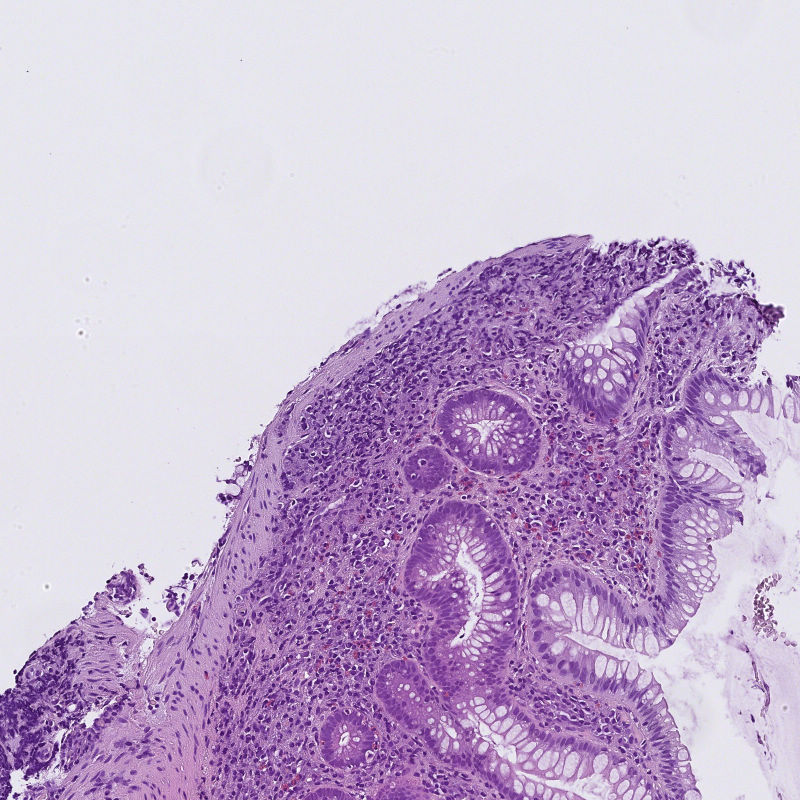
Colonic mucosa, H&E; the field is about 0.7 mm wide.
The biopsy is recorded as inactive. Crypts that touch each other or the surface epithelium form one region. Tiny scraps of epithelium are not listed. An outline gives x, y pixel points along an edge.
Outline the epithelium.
(769, 377) (764, 385) (745, 385) (712, 369) (701, 371) (687, 382) (680, 408) (665, 422) (668, 480) (657, 508) (655, 539) (661, 583) (651, 602) (636, 606) (570, 565) (546, 569) (529, 594) (529, 637) (538, 658) (564, 680) (633, 712) (649, 745) (655, 781) (604, 746) (548, 731) (512, 696) (507, 675) (521, 585) (502, 533) (475, 503) (450, 501) (436, 509) (412, 546) (403, 582) (433, 615) (424, 659) (438, 694) (415, 663) (391, 661) (375, 684) (390, 716) (439, 762) (489, 782) (507, 799) (586, 799) (546, 782) (573, 784) (595, 775) (615, 799) (700, 799) (661, 685) (654, 678) (642, 685) (643, 671) (633, 676) (623, 660) (589, 649) (572, 634) (578, 631) (644, 655) (675, 642) (703, 595) (720, 579) (714, 574) (711, 542) (743, 518) (735, 484) (692, 453) (722, 455) (748, 481) (765, 475) (764, 455) (732, 413) (754, 414) (766, 405) (772, 417); excluding (462, 543) (466, 544) (466, 553) (481, 573) (481, 580) (483, 583) (483, 599) (479, 607) (474, 605) (471, 601) (472, 594) (469, 586) (470, 583) (474, 584) (476, 582) (476, 578) (473, 576) (468, 580) (467, 571) (457, 562) (457, 556) (461, 549)
(699, 267) (684, 268) (645, 295) (613, 328) (610, 346) (602, 342) (583, 344) (582, 339) (599, 333) (620, 309) (618, 300) (566, 333) (559, 354) (558, 384) (579, 414) (603, 427) (626, 409) (641, 376) (647, 335) (657, 308) (671, 294) (702, 291) (706, 282)
(786, 374) (785, 386) (790, 392) (786, 394) (779, 407) (785, 419) (790, 417) (796, 424) (799, 423) (799, 374)
(433, 447) (418, 450) (408, 459) (403, 469) (408, 484) (423, 493) (440, 487) (450, 472) (447, 459) (440, 450)
(437, 418) (440, 434) (467, 466) (508, 476) (529, 470) (539, 459) (541, 431) (528, 411) (508, 395) (476, 389) (452, 397)
(339, 710) (329, 716) (321, 729) (321, 753) (327, 763) (337, 769) (354, 769) (368, 760) (374, 749) (376, 734) (357, 712)
(303, 799) (355, 799) (347, 792) (336, 787) (319, 788)
(378, 794) (378, 799) (426, 799) (416, 783) (409, 779) (387, 784)
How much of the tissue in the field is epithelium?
About 30%.